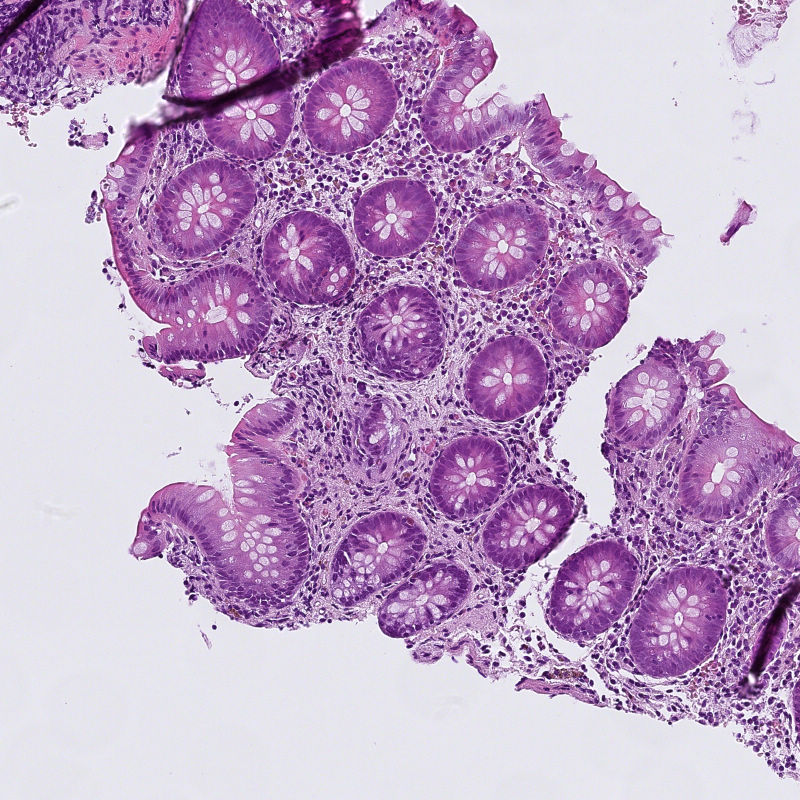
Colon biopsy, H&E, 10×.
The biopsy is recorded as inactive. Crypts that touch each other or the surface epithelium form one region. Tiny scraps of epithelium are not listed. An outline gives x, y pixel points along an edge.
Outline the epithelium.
(133, 124) (114, 163) (121, 171) (110, 176) (113, 185) (101, 204) (114, 261) (131, 297) (147, 316) (163, 325) (156, 336) (145, 341) (147, 352) (168, 365) (182, 360) (217, 363) (252, 353) (270, 329) (273, 309) (250, 272) (228, 263) (176, 285) (160, 283) (149, 274) (134, 215) (158, 140) (158, 128) (151, 122)
(205, 0) (184, 36) (181, 98) (199, 112) (215, 145) (250, 161) (269, 158) (292, 131) (299, 70) (280, 58) (263, 26) (237, 0)
(285, 0) (304, 23) (318, 29) (317, 53) (334, 59) (348, 56) (388, 17) (416, 16) (445, 49) (443, 71) (423, 109) (426, 138) (442, 150) (462, 152) (511, 133) (521, 140) (535, 167) (587, 201) (599, 226) (619, 248) (645, 266) (656, 258) (663, 231) (588, 155) (571, 147) (544, 100) (499, 105) (489, 98) (477, 107) (465, 104) (498, 57) (490, 38) (458, 7) (445, 0) (394, 0) (376, 19) (363, 21) (360, 0)
(376, 62) (351, 60) (313, 86) (303, 120) (314, 146) (332, 154) (348, 153) (369, 145) (391, 123) (398, 95) (388, 73)
(244, 172) (209, 158) (174, 179) (154, 206) (152, 227) (159, 250) (173, 259) (198, 259) (230, 239) (255, 203) (255, 189)
(283, 217) (264, 242) (263, 266) (268, 278) (292, 301) (337, 306) (345, 300) (357, 270) (345, 235) (330, 220) (311, 211)
(407, 178) (371, 188) (357, 205) (355, 231) (375, 254) (387, 258) (406, 255) (431, 233) (437, 215) (432, 197) (423, 185)
(527, 203) (500, 204) (465, 229) (454, 260) (471, 286) (496, 291) (523, 281) (538, 267) (549, 231) (544, 217)
(398, 285) (361, 314) (360, 341) (372, 365) (393, 379) (411, 382) (426, 378) (442, 361) (445, 329) (440, 306) (427, 289)
(518, 335) (488, 345) (467, 373) (465, 393) (470, 404) (497, 422) (531, 411) (546, 389) (548, 374) (542, 356) (529, 340)
(606, 261) (572, 269) (549, 300) (555, 329) (565, 341) (583, 350) (605, 346) (629, 313) (628, 286) (617, 268)
(658, 340) (612, 391) (608, 416) (612, 430) (632, 448) (655, 446) (683, 412) (687, 369) (703, 396) (679, 477) (684, 511) (696, 520) (715, 522) (743, 508) (766, 486) (780, 482) (784, 494) (766, 522) (766, 542) (775, 562) (799, 573) (797, 443) (765, 422) (723, 381) (729, 372) (712, 357) (717, 348) (710, 336) (675, 344)
(290, 392) (257, 405) (234, 429) (226, 451) (232, 502) (207, 484) (164, 487) (142, 512) (132, 545) (135, 555) (146, 560) (160, 555) (165, 547) (160, 523) (174, 523) (198, 541) (226, 596) (265, 612) (285, 605) (305, 579) (311, 556) (297, 503) (300, 477) (277, 447) (300, 413)
(422, 526) (396, 511) (358, 522) (340, 544) (331, 565) (328, 584) (333, 599) (351, 608) (398, 580) (423, 554) (427, 535)
(376, 397) (368, 404) (360, 423) (360, 439) (378, 463) (387, 464) (394, 456) (395, 441) (400, 437) (393, 434) (396, 415) (390, 399)
(492, 440) (458, 440) (437, 460) (430, 490) (439, 509) (452, 519) (479, 514) (504, 488) (510, 468) (503, 449)
(564, 493) (538, 484) (512, 494) (482, 533) (488, 557) (515, 570) (547, 556) (565, 538) (573, 521) (573, 509)
(467, 572) (452, 563) (438, 562) (416, 573) (380, 602) (379, 627) (385, 634) (403, 639) (440, 625) (467, 600) (472, 587)
(621, 544) (602, 541) (586, 546) (563, 564) (546, 613) (564, 637) (594, 639) (620, 617) (638, 575) (634, 556)
(709, 569) (676, 569) (646, 594) (632, 624) (630, 649) (639, 667) (653, 678) (666, 679) (706, 660) (719, 641) (728, 600)
(784, 599) (779, 602) (765, 622) (764, 629) (753, 649) (752, 669) (755, 672) (760, 672) (773, 658) (785, 637) (790, 604)
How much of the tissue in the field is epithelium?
About 50%.